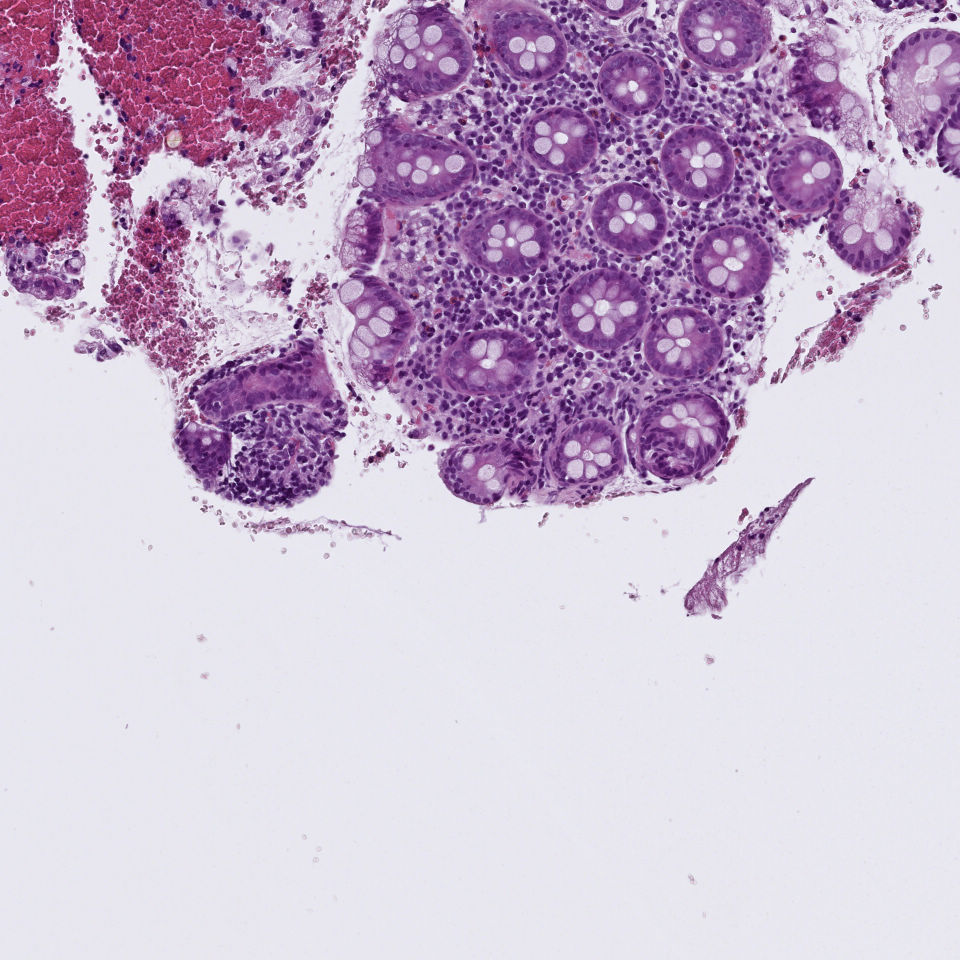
Colon biopsy, H&E, 10×.
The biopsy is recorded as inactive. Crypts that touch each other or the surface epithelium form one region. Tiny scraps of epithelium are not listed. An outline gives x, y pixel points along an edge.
Epithelium makes up about 35% of the tissue, in 24 regions, 6 cut by the border.
Epithelium:
(260, 0) (269, 18) (277, 22) (287, 21) (287, 27) (291, 30) (291, 37) (286, 43) (288, 59) (304, 59) (320, 49) (328, 27) (327, 18) (318, 1)
(442, 4) (405, 12) (391, 35) (375, 86) (363, 100) (368, 129) (356, 172) (363, 190) (345, 219) (338, 247) (341, 265) (349, 272) (338, 297) (355, 322) (347, 343) (349, 363) (357, 376) (375, 387) (392, 377) (413, 327) (407, 305) (372, 274) (384, 239) (384, 212) (412, 209) (455, 193) (476, 169) (462, 145) (427, 136) (390, 110) (393, 98) (410, 106) (455, 89) (471, 69) (474, 56) (468, 38)
(479, 0) (496, 57) (513, 76) (533, 82) (561, 68) (568, 53) (566, 44) (542, 12) (519, 0)
(558, 107) (535, 116) (527, 123) (523, 143) (536, 164) (566, 174) (580, 170) (592, 160) (598, 135) (585, 115)
(584, 0) (594, 10) (612, 19) (632, 12) (644, 0)
(625, 52) (602, 69) (599, 89) (611, 106) (637, 117) (657, 105) (664, 91) (664, 81) (655, 62) (636, 52)
(686, 127) (666, 142) (661, 166) (679, 193) (705, 200) (725, 190) (735, 163) (720, 135) (705, 127)
(687, 3) (678, 24) (682, 44) (696, 63) (719, 73) (739, 72) (760, 60) (772, 39) (772, 8) (792, 22) (805, 21) (801, 41) (793, 52) (795, 61) (787, 73) (789, 95) (814, 127) (828, 133) (859, 127) (868, 117) (863, 99) (841, 81) (844, 50) (837, 46) (826, 1)
(872, 0) (875, 5) (886, 11) (914, 6) (916, 3) (934, 13) (940, 12) (947, 3) (946, 0)
(924, 28) (905, 38) (881, 70) (884, 115) (904, 149) (935, 144) (939, 165) (959, 179) (959, 33)
(2, 257) (5, 274) (18, 292) (52, 301) (73, 299) (84, 289) (82, 279) (68, 280) (67, 273) (78, 274) (85, 260) (84, 255) (76, 249) (72, 251) (72, 257) (65, 260) (58, 270) (45, 267) (47, 251) (32, 242) (17, 241)
(479, 217) (463, 232) (462, 249) (485, 269) (517, 276) (535, 270) (548, 258) (552, 238) (546, 223) (535, 214) (509, 207)
(612, 185) (597, 198) (592, 211) (593, 226) (598, 236) (630, 255) (643, 254) (655, 248) (668, 225) (659, 200) (636, 183)
(706, 234) (693, 256) (697, 279) (706, 290) (735, 301) (765, 287) (774, 265) (773, 255) (756, 233) (742, 227) (718, 227)
(792, 140) (768, 170) (776, 197) (804, 214) (834, 202) (826, 227) (837, 256) (863, 274) (877, 274) (894, 265) (913, 237) (912, 210) (895, 196) (862, 188) (847, 190) (838, 198) (844, 170) (832, 147) (811, 136)
(73, 346) (73, 350) (76, 353) (94, 353) (95, 359) (101, 362) (114, 358) (119, 354) (122, 355) (124, 352) (115, 337) (108, 338) (98, 326) (92, 327) (89, 330) (90, 336) (94, 338) (92, 341) (80, 339)
(345, 407) (324, 350) (313, 338) (301, 340) (287, 356) (249, 366) (197, 396) (201, 412) (216, 420) (265, 402) (310, 403) (338, 417)
(535, 352) (524, 337) (513, 331) (484, 330) (466, 337) (449, 352) (441, 374) (454, 389) (475, 396) (503, 396) (531, 377) (538, 363)
(616, 270) (599, 270) (582, 276) (561, 300) (559, 318) (570, 338) (586, 348) (598, 351) (617, 348) (643, 328) (649, 308) (648, 295) (628, 274)
(667, 310) (655, 320) (645, 338) (645, 356) (661, 375) (687, 380) (709, 372) (724, 349) (718, 326) (690, 308)
(193, 420) (180, 434) (180, 448) (186, 462) (197, 476) (211, 482) (229, 461) (232, 441) (226, 432) (200, 425)
(510, 441) (491, 439) (451, 448) (440, 467) (448, 490) (481, 507) (531, 492) (536, 484) (532, 464) (524, 451)
(613, 426) (603, 420) (588, 420) (561, 437) (550, 456) (552, 472) (560, 484) (603, 487) (617, 477) (626, 456) (622, 439)
(704, 393) (678, 393) (644, 412) (635, 446) (645, 468) (665, 479) (685, 479) (717, 459) (730, 424) (720, 405)